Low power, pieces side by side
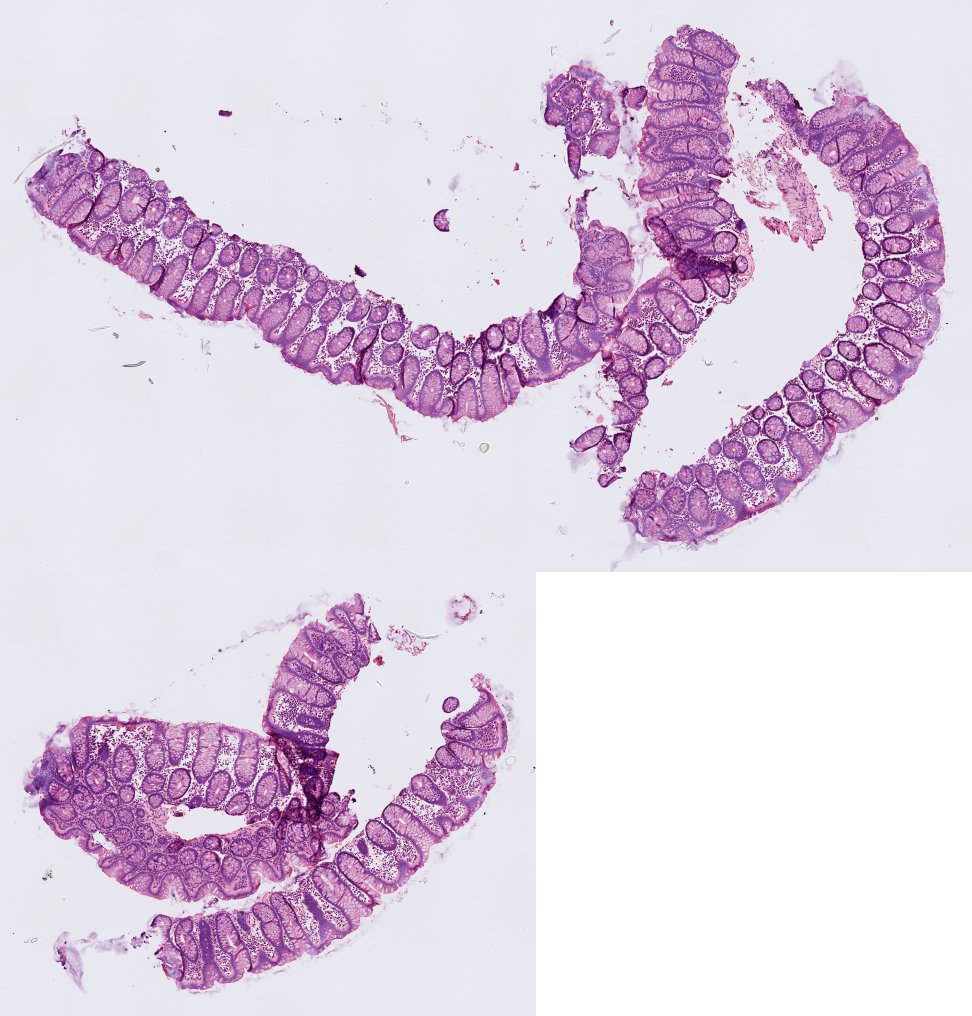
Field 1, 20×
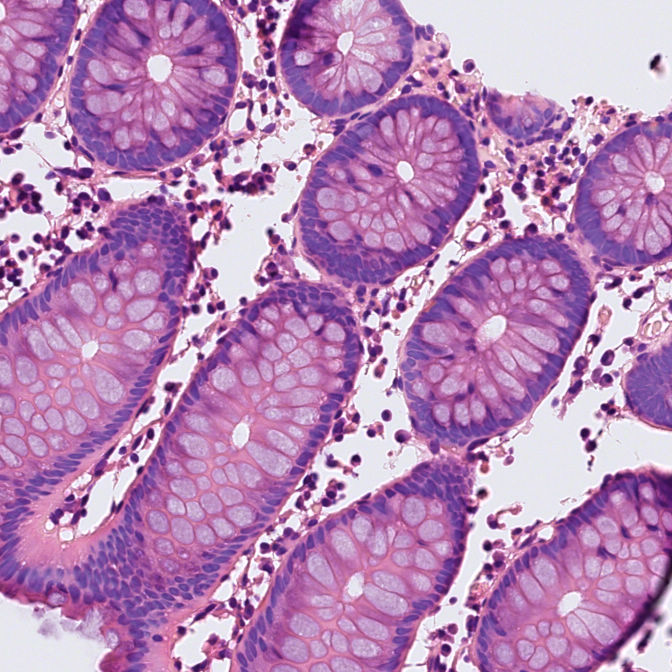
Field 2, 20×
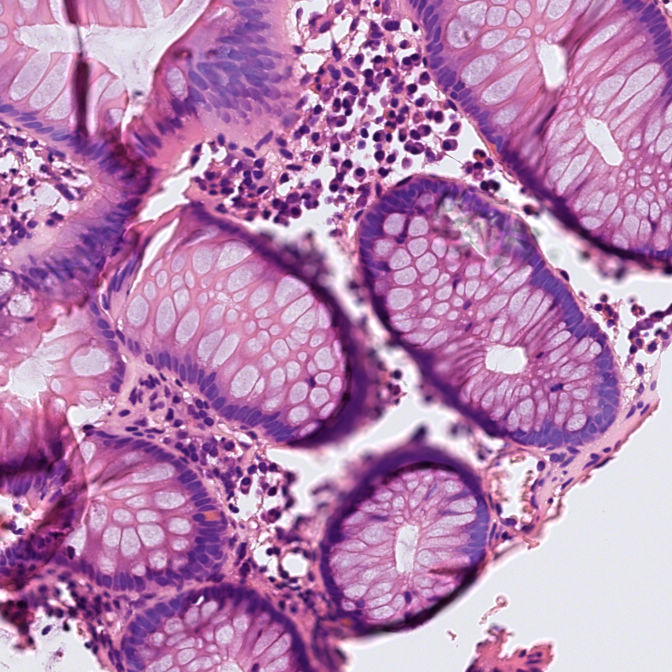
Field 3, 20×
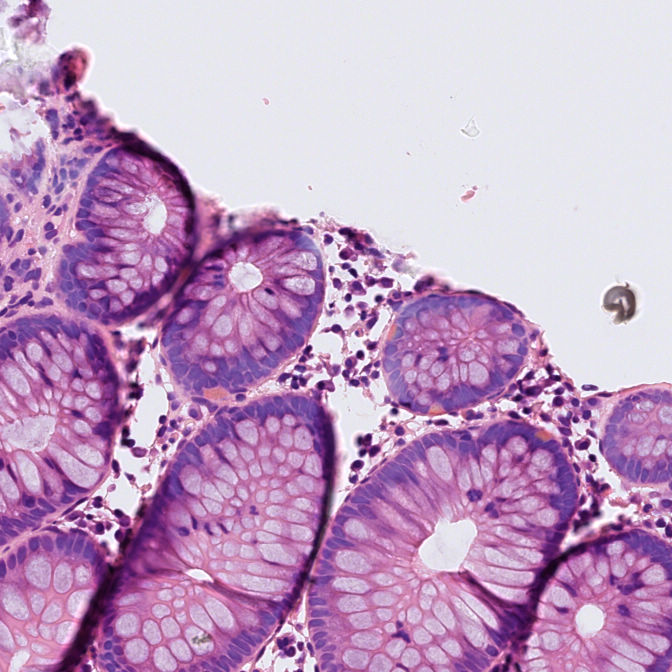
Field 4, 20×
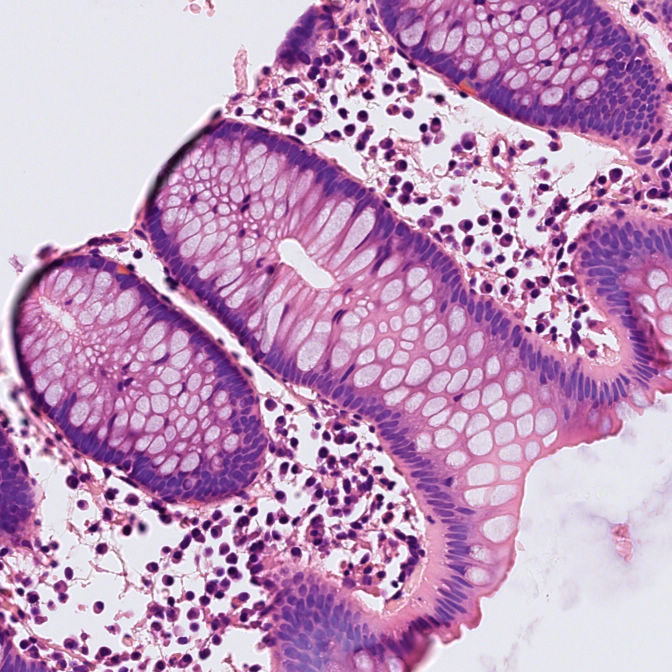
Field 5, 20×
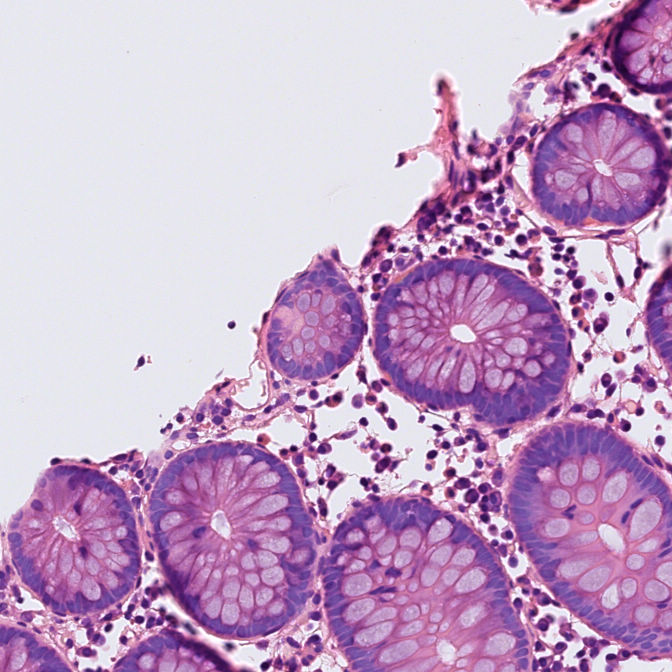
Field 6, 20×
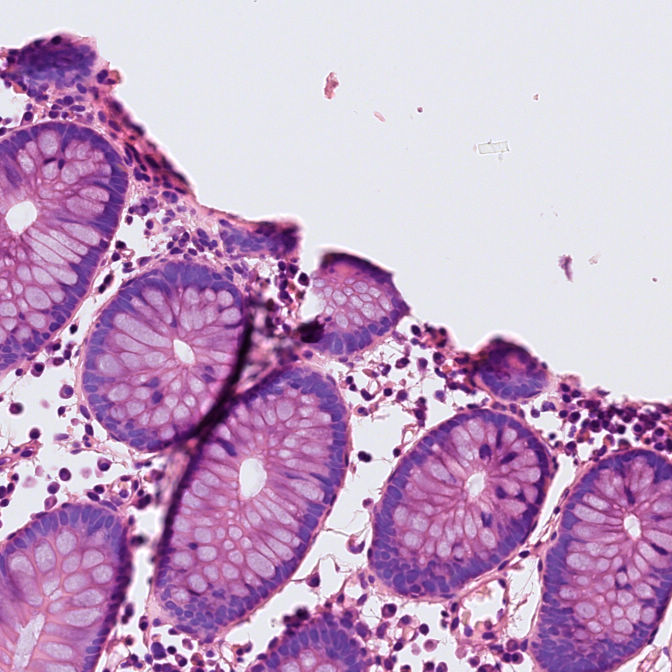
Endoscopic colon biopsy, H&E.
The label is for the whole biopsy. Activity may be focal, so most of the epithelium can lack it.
Colonic mucosa without active inflammation.